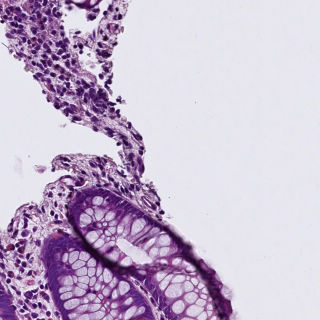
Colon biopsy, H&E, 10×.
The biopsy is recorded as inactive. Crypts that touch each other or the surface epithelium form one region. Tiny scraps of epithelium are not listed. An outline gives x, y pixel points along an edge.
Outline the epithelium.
(43, 245) (47, 286) (62, 319) (156, 319) (138, 283) (167, 319) (233, 319) (218, 277) (190, 245) (111, 190) (80, 191) (68, 209) (69, 229)
(0, 279) (0, 319) (19, 319) (13, 298)
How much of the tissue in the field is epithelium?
About 40%.